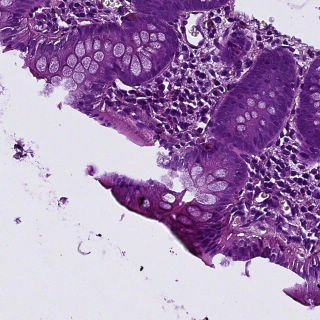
Colonic mucosa, H&E; the field is about 0.3 mm wide.
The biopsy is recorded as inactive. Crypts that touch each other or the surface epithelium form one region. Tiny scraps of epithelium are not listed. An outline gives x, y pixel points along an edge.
Epithelium makes up about 55% of the tissue, in 3 regions, 3 cut by the border.
Epithelium:
0,42 7,50 17,51 35,77 50,82 67,77 74,87 73,107 137,143 148,144 154,134 114,114 107,88 115,81 130,86 151,81 178,51 174,21 183,13 212,11 231,0 131,0 133,10 121,23 81,25 59,38 38,34 29,26 30,13 51,0 0,0
269,49 216,112 211,139 175,156 170,164 172,171 186,176 190,188 175,191 162,183 137,182 117,173 106,173 97,180 121,205 160,221 208,264 220,254 235,262 262,258 287,268 303,282 286,295 313,308 319,306 319,251 300,257 277,238 242,232 232,222 248,177 247,159 278,135 295,95 293,57 284,50
319,56 305,76 296,116 296,126 302,141 297,146 297,153 308,163 319,159